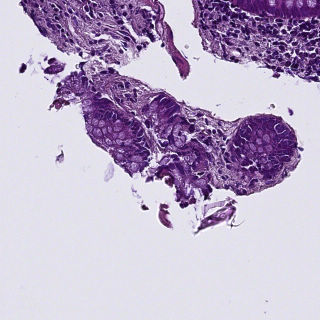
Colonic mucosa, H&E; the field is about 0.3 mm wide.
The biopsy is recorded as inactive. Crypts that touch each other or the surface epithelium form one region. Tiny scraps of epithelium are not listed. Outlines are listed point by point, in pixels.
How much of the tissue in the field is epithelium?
About 30%.
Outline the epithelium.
69,76 59,87 58,94 62,98 75,97 82,101 86,128 93,141 129,174 142,172 149,164 153,148 142,125 95,90 86,76 79,73
161,92 153,96 149,105 150,117 155,121 158,132 158,162 151,168 150,177 154,181 162,180 175,185 178,201 189,206 209,194 211,182 208,161 198,142 195,128 179,104
227,0 252,14 276,19 319,17 319,0
259,114 243,122 231,139 228,151 242,171 269,181 290,165 296,155 298,141 294,131 281,118 272,114